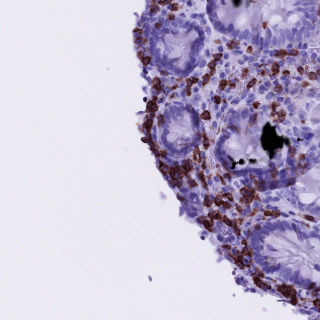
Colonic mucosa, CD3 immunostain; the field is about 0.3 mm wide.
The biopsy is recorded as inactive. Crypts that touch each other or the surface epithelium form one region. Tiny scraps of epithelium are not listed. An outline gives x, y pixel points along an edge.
Epithelium:
160,18 148,31 147,51 151,62 167,73 187,75 200,58 205,32 196,23 181,16
175,103 159,115 157,127 165,150 172,156 184,157 200,147 204,127 202,117 189,104
207,0 207,15 218,32 260,49 306,41 319,32 317,0
235,109 226,118 214,149 218,162 236,176 261,177 282,169 288,144 276,125 254,110
319,104 314,109 310,122 317,149 282,188 287,201 292,206 319,218
249,233 247,253 262,270 305,290 319,291 318,231 292,221 277,220 257,225
Epithelium makes up about 40% of the tissue, in 6 regions, 3 cut by the border.